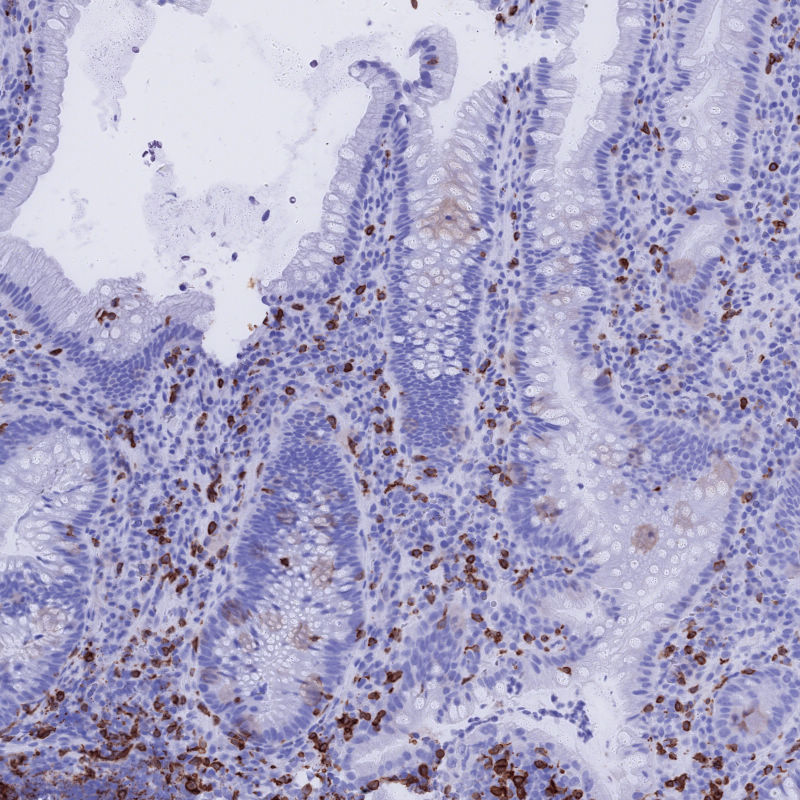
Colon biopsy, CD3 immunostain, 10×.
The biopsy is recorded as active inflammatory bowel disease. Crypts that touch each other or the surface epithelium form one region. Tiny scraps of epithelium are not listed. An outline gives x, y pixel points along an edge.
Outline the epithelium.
43,0 34,24 36,65 28,129 18,156 0,178 0,303 83,385 119,406 135,402 147,390 166,350 203,339 208,326 202,318 214,311 214,304 199,293 155,304 141,280 107,279 84,293 43,250 4,235 53,166 69,70 66,41 74,32 78,7 88,0
157,0 158,6 170,4 174,10 183,8 191,14 202,16 207,11 207,0
427,28 410,48 419,62 414,80 402,80 377,59 350,66 350,77 371,94 367,110 340,148 319,229 302,239 281,275 261,289 277,307 316,306 334,298 360,248 372,172 389,148 395,195 386,278 389,371 399,393 401,432 422,485 438,480 465,447 483,281 496,235 497,150 509,96 505,84 485,86 462,104 452,135 435,145 430,109 450,99 458,54 447,32
654,0 617,0 617,43 601,63 591,123 562,161 577,78 562,73 577,60 572,42 587,0 538,0 535,19 542,39 554,35 564,47 533,67 523,138 522,287 508,357 523,420 508,444 504,516 526,547 573,564 570,575 530,585 523,605 531,630 562,647 466,675 464,619 447,607 409,633 399,685 346,746 340,767 351,784 443,760 432,722 452,726 486,702 585,684 596,674 616,681 623,710 616,768 605,782 538,727 488,722 464,740 528,745 575,773 586,799 641,799 653,779 659,661 721,573 758,469 756,443 742,429 698,433 627,405 598,342 610,296 603,257 620,224 613,168 656,36
781,0 679,0 670,17 669,71 654,99 666,147 660,186 676,211 663,243 660,302 684,326 702,320 739,238 736,203
60,417 0,425 0,736 53,687 86,629 86,537 111,464 93,432
318,402 284,420 259,469 234,550 236,583 198,643 203,699 258,745 301,735 344,683 364,635 360,495 342,430
799,454 778,489 763,537 766,566 785,578 799,572
792,672 780,667 748,669 719,693 715,725 727,748 739,755 753,754 783,735 799,704 799,680
799,762 793,764 782,775 768,780 751,799 799,799
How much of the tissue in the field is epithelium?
About 50%.